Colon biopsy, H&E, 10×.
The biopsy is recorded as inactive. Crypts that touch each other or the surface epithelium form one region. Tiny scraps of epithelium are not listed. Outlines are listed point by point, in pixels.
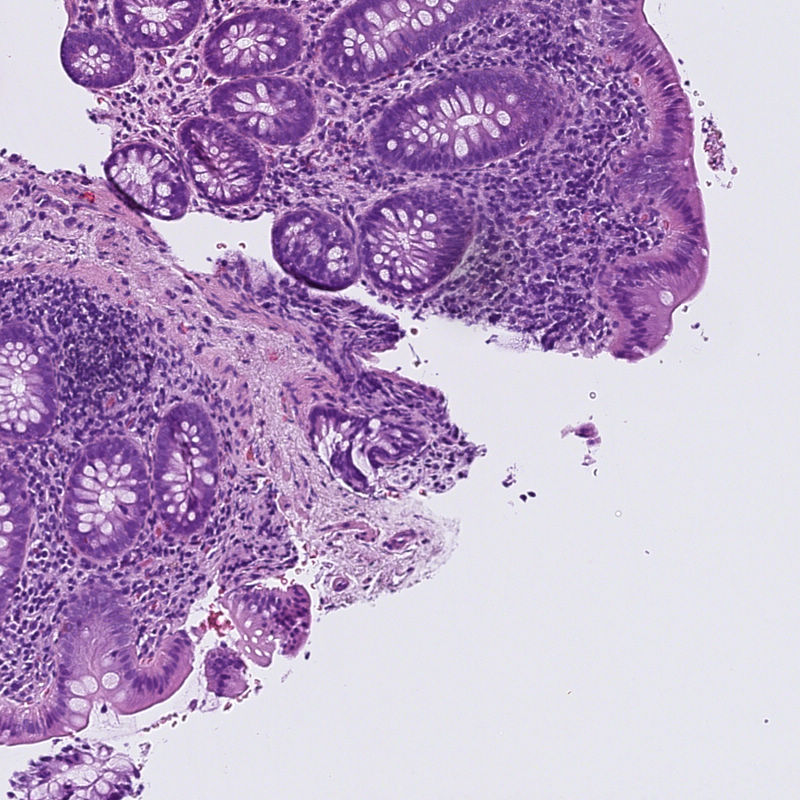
Epithelium:
(61, 44) (60, 61) (64, 70) (75, 83) (89, 89) (116, 87) (127, 82) (135, 72) (136, 64) (131, 53) (103, 33) (77, 31) (70, 33)
(295, 18) (280, 9) (260, 8) (221, 24) (203, 47) (205, 63) (220, 77) (240, 79) (214, 93) (211, 105) (220, 119) (197, 117) (184, 124) (176, 156) (148, 141) (120, 147) (104, 165) (112, 194) (135, 213) (162, 221) (185, 214) (192, 186) (217, 207) (251, 201) (266, 168) (247, 139) (291, 145) (310, 132) (316, 119) (314, 104) (300, 85) (267, 75) (295, 62) (302, 51) (304, 32)
(113, 11) (122, 33) (140, 47) (158, 50) (181, 42) (196, 28) (205, 0) (114, 0)
(322, 61) (341, 82) (386, 77) (509, 0) (360, 0) (326, 29)
(563, 105) (514, 71) (466, 71) (398, 100) (370, 132) (370, 144) (396, 169) (462, 170) (543, 137)
(599, 0) (595, 29) (614, 55) (614, 71) (641, 79) (653, 126) (648, 143) (617, 168) (617, 190) (627, 200) (649, 197) (670, 225) (662, 249) (617, 265) (599, 280) (615, 319) (609, 348) (614, 357) (632, 363) (662, 345) (674, 311) (700, 290) (709, 242) (693, 157) (692, 109) (672, 56) (647, 22) (645, 0)
(475, 218) (461, 200) (436, 187) (378, 201) (361, 220) (357, 239) (322, 211) (298, 210) (274, 226) (273, 256) (292, 277) (325, 292) (344, 290) (365, 275) (382, 290) (410, 297) (457, 267)
(13, 323) (0, 331) (0, 435) (23, 442) (49, 431) (58, 389) (48, 336)
(0, 465) (0, 632) (10, 597) (24, 562) (32, 519) (31, 502) (23, 478) (9, 467)
(126, 438) (109, 437) (83, 453) (71, 473) (63, 503) (68, 536) (82, 553) (96, 560) (118, 555) (130, 547) (151, 506) (143, 456)
(196, 403) (175, 406) (164, 417) (155, 441) (158, 513) (166, 529) (183, 538) (199, 531) (208, 520) (221, 478) (217, 432)
(302, 425) (324, 472) (342, 488) (363, 498) (372, 496) (379, 482) (406, 467) (425, 437) (417, 426) (332, 406) (315, 407)
(190, 632) (173, 633) (154, 659) (143, 663) (123, 595) (103, 586) (84, 588) (71, 597) (64, 613) (57, 672) (48, 696) (27, 708) (0, 700) (0, 745) (72, 737) (88, 726) (96, 705) (102, 712) (111, 708) (127, 715) (167, 700) (193, 670) (195, 643)
(305, 587) (294, 584) (283, 590) (243, 585) (224, 596) (221, 604) (240, 637) (231, 647) (222, 644) (206, 654) (204, 676) (210, 693) (233, 699) (247, 691) (244, 656) (266, 668) (276, 650) (283, 656) (300, 650) (312, 619) (311, 597)
(143, 766) (128, 754) (81, 740) (59, 754) (31, 760) (29, 769) (15, 772) (9, 783) (15, 799) (135, 798) (144, 786) (135, 788) (132, 779) (141, 777)
Epithelium makes up about 40% of the tissue, in 15 regions, 7 cut by the border.